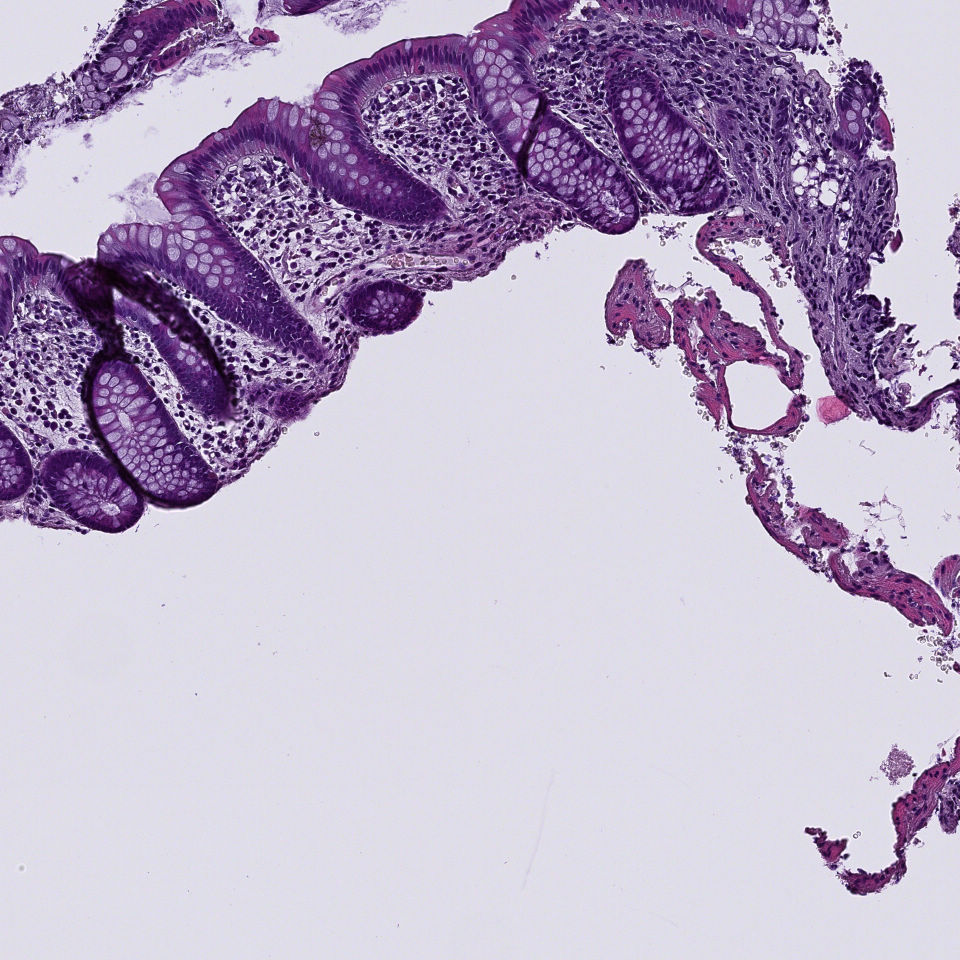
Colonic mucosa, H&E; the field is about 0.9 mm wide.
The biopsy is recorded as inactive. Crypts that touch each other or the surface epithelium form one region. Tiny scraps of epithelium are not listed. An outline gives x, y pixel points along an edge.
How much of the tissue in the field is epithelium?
About 35%.
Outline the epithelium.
581,0 514,0 474,34 395,42 333,71 308,105 259,99 230,126 166,167 154,188 170,216 167,221 114,224 100,236 93,258 74,262 19,237 0,236 0,352 14,297 48,291 87,316 138,326 197,410 210,419 230,418 236,401 231,380 179,300 145,276 154,271 172,277 219,317 266,344 316,364 328,352 265,267 220,223 208,194 217,178 240,160 277,156 350,209 393,225 437,220 446,207 439,193 364,135 367,100 403,78 461,77 482,120 528,183 604,234 629,232 641,215 630,180 551,109 533,80 531,59
213,1 170,0 125,16 95,59 77,72 76,84 86,106 97,112 106,111 124,100 134,79 165,71 185,56 179,47 168,50 165,47 188,30 216,21 219,12
280,0 285,10 295,17 313,14 340,0
592,0 613,12 756,37 786,51 811,51 819,43 820,21 810,0
614,54 607,103 635,172 673,213 690,217 719,209 730,189 716,152 668,102 655,76 632,56
854,57 845,63 849,71 841,79 844,83 836,98 836,115 827,126 828,137 835,148 857,160 873,142 878,142 884,150 891,150 894,139 890,122 881,108 880,93 871,78 871,66 866,60
121,348 99,354 84,380 84,410 104,455 62,450 42,475 60,510 107,534 133,527 148,503 186,509 207,501 218,487 211,467
417,291 395,280 364,283 351,294 346,313 354,324 375,334 400,331 417,318 422,307
0,419 0,502 8,503 27,492 34,471 25,448
302,389 285,390 275,402 273,412 284,423 300,421 308,415 312,399